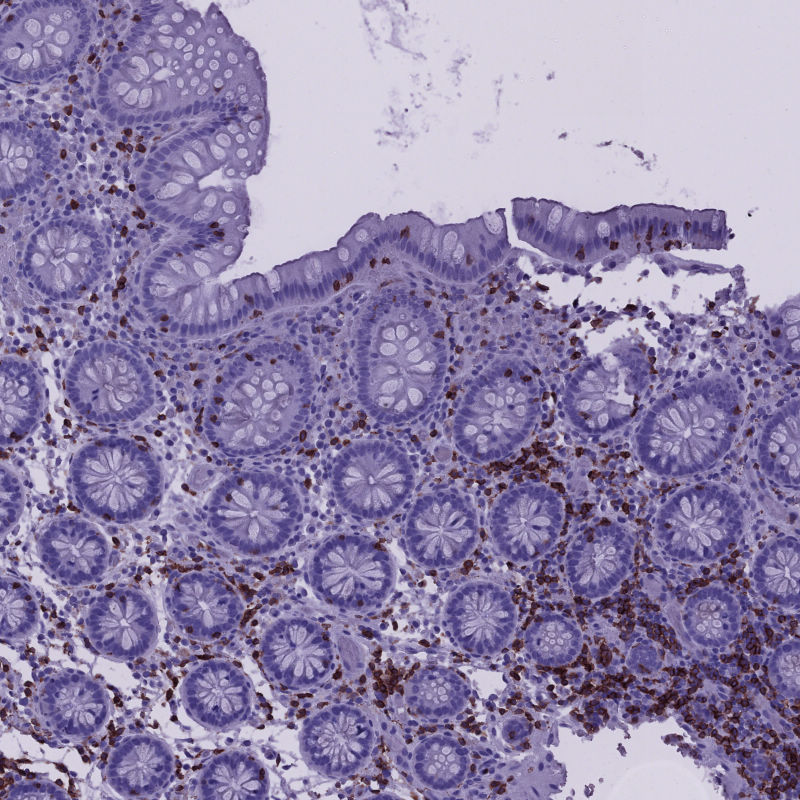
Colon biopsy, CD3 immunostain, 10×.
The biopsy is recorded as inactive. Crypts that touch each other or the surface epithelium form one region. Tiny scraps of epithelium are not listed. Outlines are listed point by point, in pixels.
Epithelium:
15,120 0,121 0,201 41,185 58,163 52,137 39,127
88,0 24,0 0,25 0,74 15,83 36,84 73,69 94,33 95,12
129,0 130,27 96,85 100,114 118,127 202,120 160,145 136,173 144,208 174,232 143,271 136,311 165,333 195,339 365,282 370,292 352,334 357,399 384,424 419,415 442,387 446,332 434,303 399,268 414,265 457,283 476,280 513,246 506,208 445,224 419,212 371,212 331,248 223,282 251,223 247,180 268,153 265,73 257,51 219,9
85,216 51,220 28,242 24,272 35,288 50,299 79,300 100,282 110,267 110,249 95,221
511,209 511,224 519,239 552,258 575,263 595,262 616,253 720,249 729,235 725,213 715,209 648,204 589,212 560,201 522,198
0,360 0,444 10,445 23,439 37,424 43,407 43,390 30,365 19,359
74,357 64,376 64,393 78,414 100,424 126,423 151,409 155,400 152,376 126,348 98,342
307,350 290,340 267,340 226,365 215,378 202,429 212,447 232,457 260,456 280,449 304,430 316,384
519,359 497,360 474,378 448,426 458,447 475,460 505,457 533,431 540,413 539,389
643,344 619,340 569,378 562,405 567,420 577,431 604,435 618,431 634,417 650,372
731,381 720,376 674,390 650,408 635,439 639,458 650,471 686,477 707,470 722,457 743,414 742,397
799,295 767,312 773,347 792,362 799,362
0,465 0,537 18,521 24,508 24,492 17,477
82,448 72,462 70,477 77,498 91,513 112,522 134,522 158,503 163,470 149,448 118,437 101,438
233,475 221,482 209,499 211,529 224,544 243,555 260,556 279,550 300,518 296,492 271,472
363,440 339,455 331,487 347,512 367,520 379,520 395,512 407,498 414,483 414,472 406,455 392,445
455,491 438,491 423,496 408,516 405,532 408,549 413,558 426,567 451,568 469,554 476,542 479,530 477,515
544,486 518,487 503,495 491,511 494,543 512,561 527,562 539,557 558,536 562,507 557,496
736,494 707,484 674,496 656,520 656,535 666,551 698,563 722,555 736,543 745,525 745,511
799,398 764,425 757,449 765,473 786,485 799,485
0,579 0,637 25,637 34,630 38,621 36,602 23,584
66,515 55,521 38,542 39,556 49,571 66,584 91,582 106,569 109,556 107,542 91,525
107,592 88,613 86,626 90,638 111,658 130,659 145,654 158,635 158,616 152,601 132,589
183,576 174,584 169,603 176,622 201,639 213,639 231,630 239,619 241,605 230,586 204,573
281,619 263,635 261,660 269,673 286,685 296,688 313,686 329,673 332,666 333,648 329,635 319,625 306,619
337,535 314,555 310,566 311,586 327,603 339,609 369,609 387,596 394,583 392,556 384,546 369,538
473,582 448,600 445,610 448,625 462,648 477,655 492,655 510,639 516,610 508,594 496,585
536,617 524,637 524,646 531,658 544,667 563,667 573,663 582,647 582,637 575,625 555,613
616,523 603,520 594,524 571,545 566,574 576,593 589,597 605,595 626,575 632,544 626,531
707,587 688,599 682,621 695,642 704,647 721,648 738,632 739,609 730,595 717,587
786,537 772,541 758,555 753,577 765,599 791,607 799,604 799,542
68,669 44,685 40,709 52,725 65,735 88,738 107,719 109,703 106,692 89,676
151,735 132,737 112,754 106,776 119,793 131,797 151,795 167,782 173,768 172,753 164,742
209,661 186,675 181,695 187,713 213,729 227,729 250,710 249,686 244,675 230,663
201,774 201,799 264,799 268,791 268,775 262,763 240,751 217,756
357,708 334,706 305,723 299,748 309,767 334,778 348,776 364,764 374,733 367,716
428,665 409,681 405,690 405,703 418,716 451,719 465,706 469,697 469,687 460,676 446,667
451,732 447,736 429,738 414,754 415,774 422,783 438,791 457,787 469,768 467,750
511,719 504,725 502,729 502,735 508,743 512,745 518,745 529,737 531,731 521,720
642,643 637,645 631,652 629,664 639,673 649,674 659,668 660,657 658,651 653,646 647,643
793,640 774,651 767,670 778,692 787,698 799,699 799,641
4,798 69,799 63,791 53,783 43,780 33,780 19,783 11,788
Epithelium makes up about 45% of the tissue, in 42 regions, 12 cut by the border.